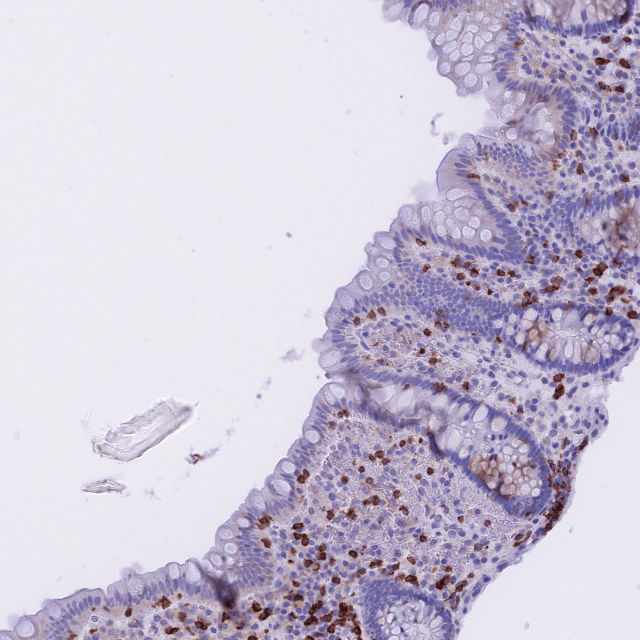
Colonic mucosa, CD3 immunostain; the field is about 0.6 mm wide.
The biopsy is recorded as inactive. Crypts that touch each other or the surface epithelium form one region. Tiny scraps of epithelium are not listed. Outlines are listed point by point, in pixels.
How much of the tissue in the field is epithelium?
About 50%.
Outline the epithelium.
(637, 0) (382, 0) (390, 21) (425, 32) (438, 74) (463, 95) (483, 94) (498, 122) (464, 134) (435, 174) (438, 201) (404, 205) (387, 230) (374, 234) (364, 267) (335, 292) (324, 314) (326, 330) (313, 346) (327, 382) (313, 398) (300, 436) (263, 486) (219, 527) (204, 557) (128, 570) (105, 589) (84, 587) (48, 599) (1, 630) (0, 639) (80, 639) (100, 618) (131, 617) (184, 600) (234, 608) (270, 588) (278, 561) (268, 532) (298, 511) (346, 419) (423, 439) (432, 455) (511, 519) (527, 521) (545, 510) (553, 474) (530, 429) (507, 410) (444, 383) (380, 366) (362, 348) (358, 331) (368, 320) (412, 316) (437, 331) (500, 346) (544, 372) (575, 377) (607, 372) (633, 350) (638, 327) (620, 314) (573, 300) (481, 294) (439, 275) (418, 253) (433, 247) (490, 263) (528, 263) (523, 236) (488, 193) (483, 175) (494, 173) (545, 196) (558, 184) (583, 107) (568, 87) (520, 73) (525, 32) (593, 39) (624, 27)
(639, 110) (634, 110) (610, 124) (607, 130) (607, 135) (614, 142) (628, 150) (639, 148)
(639, 269) (639, 185) (609, 194) (562, 195) (552, 205) (552, 221) (581, 251) (616, 266)
(361, 586) (362, 617) (372, 639) (455, 639) (450, 612) (432, 596) (392, 577) (369, 578)